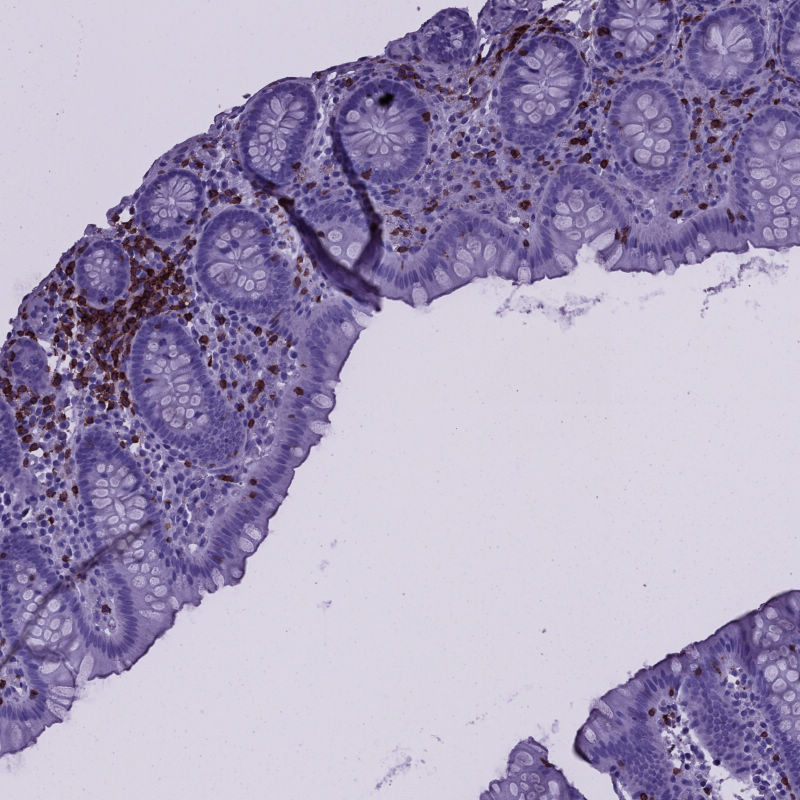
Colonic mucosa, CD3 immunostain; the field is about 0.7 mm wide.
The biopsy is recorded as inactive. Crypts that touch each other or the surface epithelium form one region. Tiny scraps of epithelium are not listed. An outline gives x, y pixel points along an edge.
Epithelium makes up about 60% of the tissue, in 16 regions, 7 cut by the border.
Epithelium:
799,116 780,107 755,115 733,156 727,203 680,224 637,224 599,178 578,166 553,177 529,237 460,211 412,258 386,252 374,213 339,201 307,211 298,231 311,260 343,297 316,308 296,294 289,261 273,247 260,216 237,208 220,213 196,252 203,287 225,308 261,319 296,346 298,371 275,402 271,445 217,514 205,544 190,549 172,542 132,455 102,429 84,434 75,452 76,484 94,559 114,600 115,627 106,633 90,623 73,588 27,536 11,533 1,540 0,618 29,692 20,701 0,695 0,761 60,723 88,682 129,669 184,607 242,580 296,470 324,436 363,320 385,299 418,308 492,276 517,285 558,279 577,267 585,248 608,272 657,275 722,252 799,247
300,82 281,82 261,92 241,122 239,149 243,166 262,186 274,188 287,183 299,170 317,123 317,101 310,89
379,79 341,102 330,135 348,174 389,184 411,177 428,149 430,112 401,83
547,0 490,0 476,23 457,9 445,10 420,25 423,54 439,66 459,64 473,52 478,30 491,35 510,31 538,14
556,35 525,44 501,78 495,112 506,138 524,149 550,142 582,92 581,55 574,44
605,0 597,16 595,36 603,59 617,67 635,67 656,59 674,33 672,0
645,78 625,86 612,100 607,142 625,179 658,197 677,185 686,167 687,117 667,84
745,8 727,7 707,16 687,45 687,68 710,91 734,92 762,63 765,34 758,19
799,1 793,6 785,18 781,32 781,55 783,66 787,72 798,81
100,239 81,249 76,265 76,283 88,300 106,304 125,290 129,268 128,259 121,248 113,242
187,170 171,169 159,174 143,189 137,206 137,217 142,228 156,240 172,241 180,238 196,221 203,207 203,186 198,177
19,338 5,354 8,366 31,391 40,392 45,389 49,376 47,358 39,344 28,338
148,321 130,357 136,408 163,442 187,451 203,465 237,460 248,449 248,435 219,393 200,351 172,320
0,397 0,475 19,485 24,475 15,423 6,402
799,589 772,597 610,689 577,732 576,754 613,776 632,799 672,799 673,763 656,726 656,708 669,699 680,703 714,760 734,778 747,780 751,768 742,725 724,692 725,665 732,661 753,682 799,799
479,799 587,799 549,761 549,751 546,746 531,736 521,740 512,749 508,756 505,775 492,781